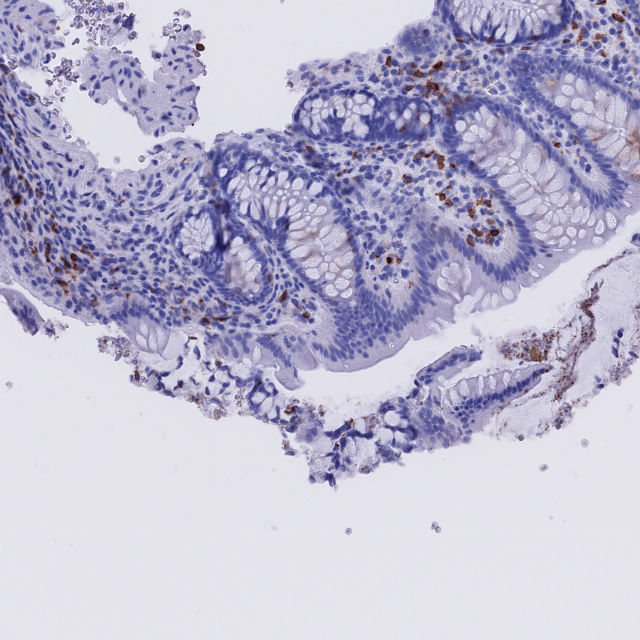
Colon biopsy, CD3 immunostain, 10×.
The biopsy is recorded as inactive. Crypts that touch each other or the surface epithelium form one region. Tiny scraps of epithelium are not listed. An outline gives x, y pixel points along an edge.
Epithelium makes up about 45% of the tissue, in 6 regions, 3 cut by the border.
Epithelium:
638,96 578,59 522,55 511,61 509,71 521,96 562,121 600,173 600,182 593,184 522,114 498,99 462,97 440,118 417,95 381,96 338,85 305,95 291,129 314,141 425,141 440,127 442,147 488,186 509,219 506,249 488,253 439,208 417,206 406,223 412,274 399,291 380,290 367,280 352,218 328,183 239,141 215,149 211,176 224,199 276,244 324,312 311,333 284,328 215,335 203,342 203,350 215,360 249,363 240,383 249,410 268,424 284,426 303,444 310,484 331,485 387,459 402,461 403,454 466,444 495,414 554,373 553,363 535,360 469,376 485,350 477,343 456,345 413,373 407,388 375,412 327,430 321,414 305,404 295,405 285,418 283,392 276,385 297,389 303,382 300,371 368,369 411,340 452,325 466,298 496,299 500,306 516,301 523,288 615,237 639,210
396,34 394,40 396,47 407,55 430,55 443,41 442,33 437,27 421,21 405,26
436,0 453,33 470,42 506,47 557,38 571,23 568,0
180,213 170,229 174,251 235,303 255,306 269,296 273,274 268,259 245,227 214,203
0,287 0,297 4,299 2,302 15,317 22,330 30,335 39,333 47,321 38,308 22,291 7,284
82,316 91,324 115,326 133,346 151,355 160,355 168,346 170,328 137,297 122,297 112,305 87,310